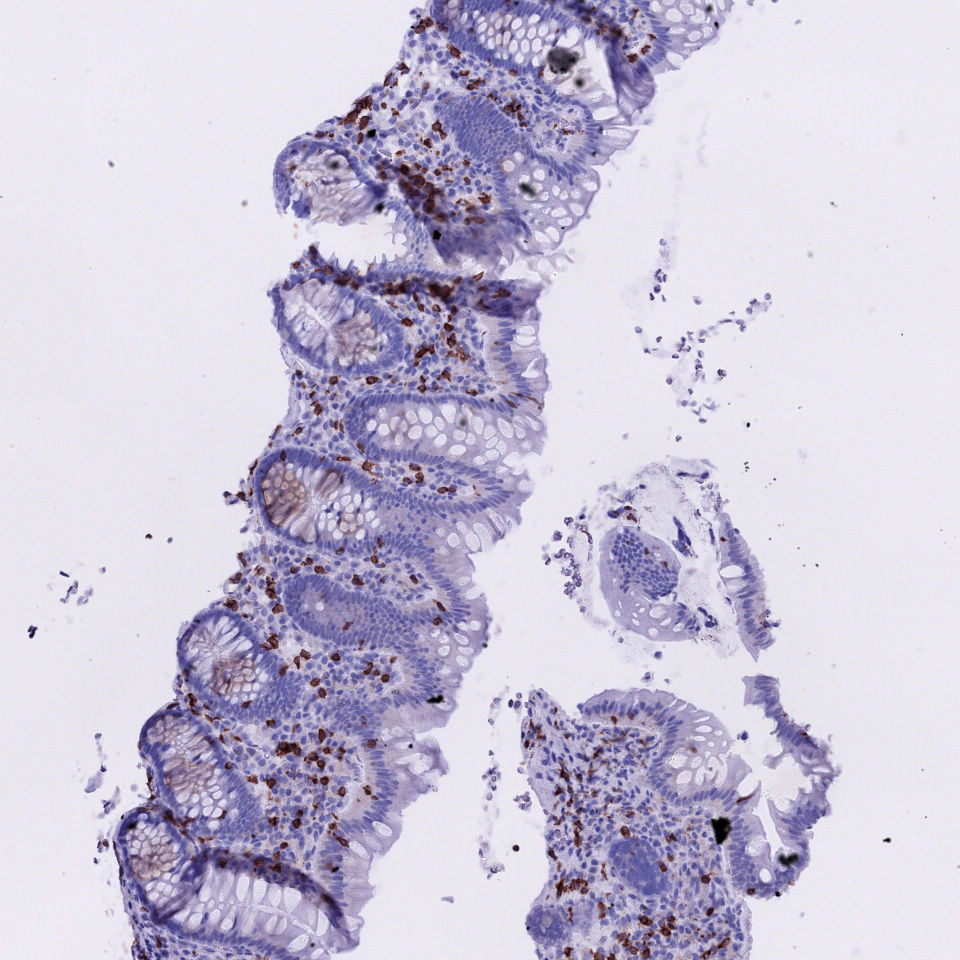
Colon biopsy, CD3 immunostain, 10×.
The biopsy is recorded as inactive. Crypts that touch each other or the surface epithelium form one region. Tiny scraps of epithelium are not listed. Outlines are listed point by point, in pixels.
Epithelium:
(733, 0) (629, 0) (649, 25) (637, 54) (617, 34) (527, 0) (433, 0) (443, 37) (512, 75) (530, 77) (551, 102) (580, 118) (566, 152) (547, 154) (486, 98) (454, 90) (440, 95) (436, 115) (459, 148) (487, 168) (496, 208) (463, 227) (441, 227) (409, 210) (334, 142) (300, 140) (277, 158) (279, 214) (290, 208) (298, 219) (318, 215) (348, 224) (392, 211) (391, 235) (405, 237) (404, 253) (392, 260) (384, 253) (379, 262) (367, 261) (364, 271) (352, 258) (344, 267) (334, 253) (324, 257) (316, 243) (303, 250) (310, 267) (271, 292) (276, 327) (296, 354) (351, 379) (394, 368) (405, 352) (404, 329) (350, 282) (409, 282) (482, 316) (499, 392) (484, 398) (385, 392) (357, 399) (345, 413) (348, 436) (371, 460) (433, 466) (469, 479) (475, 493) (456, 501) (389, 487) (348, 463) (301, 448) (272, 451) (261, 462) (255, 497) (271, 533) (321, 553) (392, 553) (425, 574) (438, 599) (401, 605) (318, 574) (301, 575) (287, 586) (286, 609) (312, 637) (342, 648) (385, 651) (401, 665) (404, 680) (376, 699) (345, 695) (326, 709) (331, 729) (358, 747) (365, 783) (324, 837) (318, 881) (284, 863) (195, 854) (162, 815) (145, 807) (132, 811) (116, 841) (126, 877) (157, 925) (185, 940) (242, 947) (264, 959) (331, 959) (359, 945) (365, 923) (360, 912) (373, 896) (372, 864) (399, 839) (403, 810) (430, 787) (427, 772) (417, 772) (409, 760) (426, 753) (416, 735) (448, 723) (463, 675) (487, 647) (491, 615) (484, 593) (470, 596) (476, 586) (470, 555) (483, 551) (485, 538) (496, 544) (520, 522) (520, 508) (532, 492) (528, 471) (515, 473) (504, 460) (513, 452) (538, 451) (546, 434) (551, 383) (538, 337) (540, 293) (525, 278) (501, 277) (515, 261) (531, 262) (560, 245) (590, 214) (600, 183) (594, 167) (632, 141) (627, 128) (655, 97) (654, 77) (675, 69) (668, 54) (687, 59) (711, 43); excluding (587, 41) (593, 41) (596, 48) (603, 51) (604, 59) (608, 69) (608, 76) (615, 92) (614, 97) (608, 95) (606, 90) (598, 82) (593, 80) (591, 76) (591, 70) (589, 68) (584, 68) (582, 66) (587, 58) (585, 43)
(195, 617) (177, 642) (189, 686) (239, 722) (273, 725) (286, 719) (301, 697) (297, 675) (238, 613) (217, 608)
(613, 527) (601, 542) (600, 589) (612, 617) (627, 632) (653, 641) (697, 640) (701, 624) (680, 597) (676, 555) (638, 525)
(719, 512) (719, 571) (730, 566) (740, 569) (739, 574) (720, 576) (734, 605) (741, 640) (756, 659) (774, 642) (762, 573) (740, 530) (728, 514)
(141, 729) (139, 745) (180, 821) (211, 839) (259, 836) (269, 824) (262, 800) (229, 762) (210, 728) (179, 708) (166, 706)
(581, 701) (578, 709) (588, 721) (642, 726) (659, 734) (658, 750) (647, 770) (648, 786) (675, 808) (703, 806) (717, 813) (716, 837) (739, 891) (768, 898) (797, 880) (810, 859) (813, 826) (829, 813) (827, 792) (834, 770) (826, 747) (784, 709) (772, 677) (763, 673) (747, 676) (744, 702) (760, 708) (772, 721) (772, 733) (783, 754) (791, 757) (810, 781) (810, 789) (799, 788) (786, 809) (768, 803) (782, 843) (773, 855) (762, 821) (753, 813) (761, 788) (746, 795) (739, 792) (750, 768) (735, 756) (722, 759) (733, 740) (712, 713) (661, 689) (613, 689)
(610, 845) (609, 861) (625, 884) (644, 896) (657, 896) (669, 890) (670, 872) (657, 851) (646, 841) (626, 836)
(594, 899) (582, 897) (550, 908) (535, 908) (527, 918) (528, 930) (534, 940) (543, 946) (570, 942) (596, 927)
Epithelium makes up about 55% of the tissue, in 8 regions, 1 cut by the border.